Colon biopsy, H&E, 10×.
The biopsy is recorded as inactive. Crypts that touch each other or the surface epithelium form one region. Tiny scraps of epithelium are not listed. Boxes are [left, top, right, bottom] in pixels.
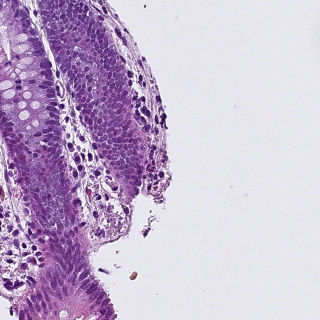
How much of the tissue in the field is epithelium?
About 60%.
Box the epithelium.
[0, 0, 117, 319]
[36, 0, 147, 202]